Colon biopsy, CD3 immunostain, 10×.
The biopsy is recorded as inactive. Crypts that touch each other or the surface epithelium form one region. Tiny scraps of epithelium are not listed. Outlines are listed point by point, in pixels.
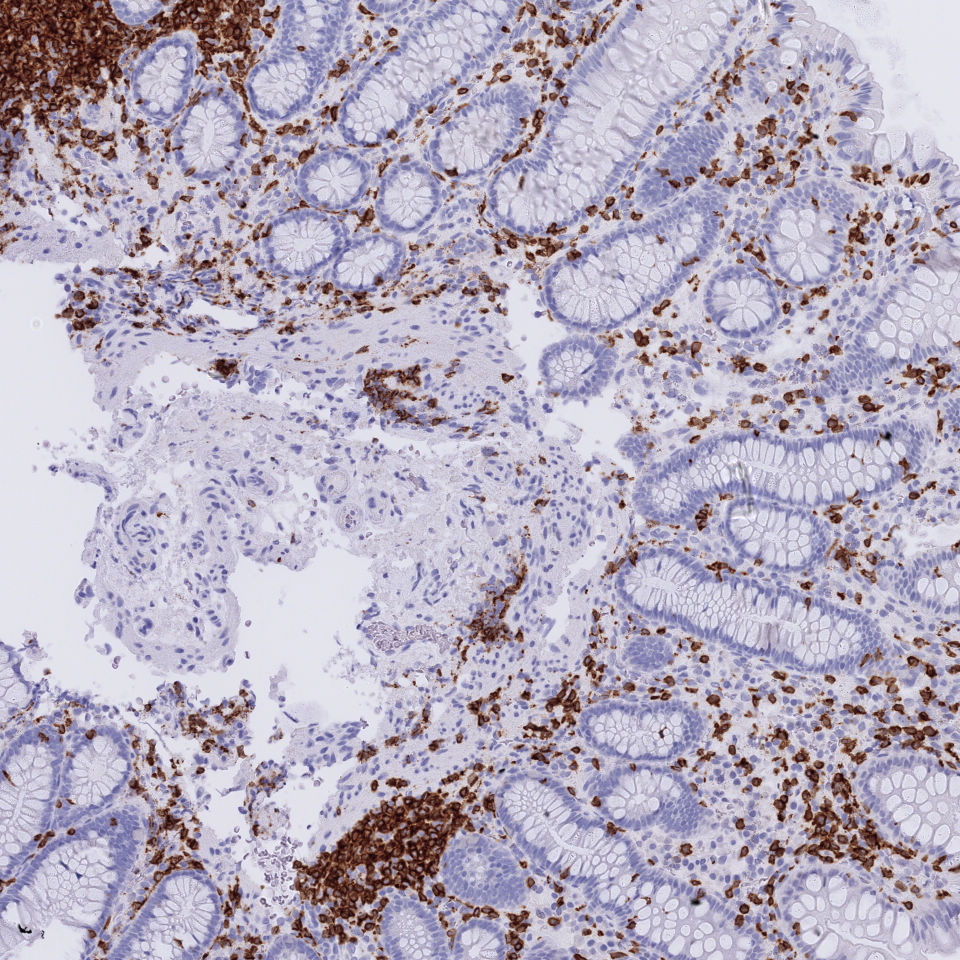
Epithelium makes up about 40% of the tissue, in 26 regions, 16 cut by the border.
Epithelium:
(115, 15) (124, 22) (143, 25) (170, 0) (109, 0)
(181, 36) (167, 36) (154, 43) (131, 70) (133, 102) (149, 119) (169, 121) (176, 116) (193, 87) (197, 52)
(218, 84) (207, 85) (172, 130) (176, 167) (185, 179) (206, 186) (231, 173) (251, 143) (247, 114) (234, 93)
(252, 111) (270, 123) (306, 113) (327, 80) (355, 2) (376, 16) (390, 16) (414, 0) (280, 0) (279, 36) (247, 77)
(529, 0) (442, 0) (418, 17) (343, 98) (342, 138) (364, 150) (398, 138) (503, 53)
(530, 89) (511, 81) (487, 87) (459, 105) (428, 145) (431, 165) (457, 181) (484, 176) (529, 128) (535, 110)
(489, 181) (490, 214) (520, 238) (584, 225) (763, 7) (772, 20) (744, 67) (748, 106) (781, 113) (812, 76) (830, 79) (844, 103) (826, 139) (836, 158) (858, 177) (924, 193) (937, 222) (925, 249) (873, 299) (844, 355) (822, 370) (815, 399) (857, 394) (959, 353) (959, 167) (934, 141) (915, 149) (916, 133) (906, 132) (892, 156) (887, 133) (876, 132) (883, 93) (869, 63) (805, 0) (630, 0) (575, 66) (535, 149)
(725, 120) (679, 134) (646, 172) (636, 196) (651, 215) (572, 248) (544, 272) (549, 312) (578, 333) (548, 346) (538, 361) (550, 399) (584, 403) (601, 396) (621, 358) (609, 336) (672, 299) (716, 252) (732, 193) (720, 183) (702, 185) (700, 177) (729, 142)
(556, 0) (561, 8) (572, 13) (592, 11) (609, 0)
(335, 146) (316, 154) (299, 170) (297, 190) (309, 207) (273, 219) (261, 244) (266, 267) (282, 281) (308, 281) (327, 272) (336, 289) (363, 299) (401, 272) (408, 247) (400, 237) (419, 233) (435, 219) (443, 206) (443, 190) (420, 160) (403, 157) (377, 181) (374, 209) (383, 231) (357, 235) (345, 244) (339, 221) (330, 212) (356, 207) (370, 188) (372, 171) (359, 155)
(846, 181) (818, 177) (791, 184) (762, 217) (768, 263) (795, 289) (820, 287) (843, 265) (851, 227) (866, 204) (865, 194)
(732, 264) (713, 274) (703, 287) (703, 309) (724, 337) (748, 341) (764, 336) (782, 317) (779, 294) (761, 268)
(959, 393) (931, 421) (902, 416) (814, 437) (764, 427) (726, 430) (661, 461) (655, 459) (658, 438) (636, 427) (617, 447) (638, 477) (631, 501) (646, 525) (678, 528) (725, 502) (723, 531) (741, 558) (773, 574) (801, 575) (822, 566) (832, 551) (821, 511) (878, 498) (910, 481) (931, 447) (959, 457)
(0, 638) (0, 726) (9, 724) (28, 707) (32, 698) (32, 682) (23, 672) (23, 660) (19, 653)
(618, 565) (615, 592) (629, 609) (736, 655) (830, 680) (897, 680) (909, 669) (878, 620) (842, 603) (714, 570) (674, 546) (645, 546)
(622, 653) (629, 666) (644, 674) (652, 674) (668, 668) (676, 660) (671, 644) (655, 633) (645, 633) (634, 637) (627, 643)
(959, 541) (909, 558) (877, 562) (872, 569) (877, 586) (928, 616) (959, 620)
(113, 725) (86, 730) (70, 747) (60, 731) (40, 725) (1, 756) (0, 887) (48, 828) (63, 834) (0, 896) (0, 959) (42, 939) (53, 919) (80, 928) (85, 957) (141, 854) (144, 812) (134, 804) (106, 810) (135, 770) (129, 743)
(495, 790) (496, 815) (529, 860) (578, 890) (637, 945) (665, 959) (766, 959) (753, 916) (658, 867) (628, 835) (656, 829) (688, 841) (717, 830) (694, 784) (669, 765) (709, 730) (710, 718) (696, 702) (608, 700) (581, 715) (588, 747) (619, 762) (589, 786) (597, 817) (545, 772) (519, 770)
(873, 761) (856, 782) (864, 812) (911, 852) (959, 879) (959, 850) (947, 851) (959, 837) (959, 792) (950, 790) (959, 767) (916, 751)
(217, 883) (195, 867) (165, 874) (118, 943) (101, 959) (164, 959) (156, 953) (157, 940) (170, 947) (167, 959) (203, 959) (224, 919)
(452, 842) (440, 863) (442, 882) (451, 894) (499, 911) (515, 911) (529, 901) (530, 884) (523, 869) (499, 842) (479, 833)
(778, 895) (803, 959) (928, 959) (959, 949) (959, 891) (943, 891) (912, 911) (845, 867) (799, 870)
(263, 959) (321, 959) (317, 950) (305, 940) (285, 935) (271, 945)
(379, 918) (377, 933) (390, 959) (509, 958) (507, 933) (488, 919) (466, 920) (457, 929) (450, 951) (438, 916) (413, 897) (397, 896)
(522, 959) (574, 958) (565, 948) (559, 946) (550, 939) (542, 939) (534, 944)